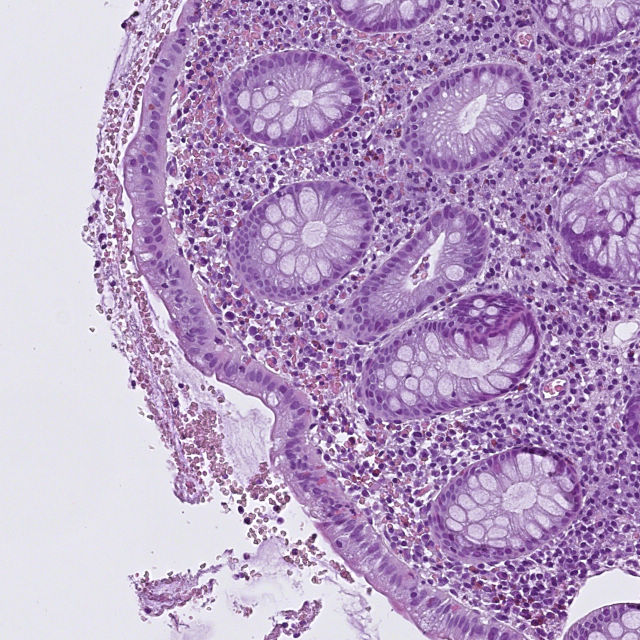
Colonic mucosa, H&E; the field is about 0.6 mm wide.
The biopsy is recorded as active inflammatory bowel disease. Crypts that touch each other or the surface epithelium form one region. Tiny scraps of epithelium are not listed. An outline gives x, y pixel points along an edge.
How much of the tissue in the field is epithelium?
About 40%.
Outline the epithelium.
(188, 0) (175, 23) (176, 29) (162, 34) (156, 62) (143, 91) (139, 126) (122, 160) (123, 185) (133, 220) (131, 254) (138, 273) (163, 303) (187, 361) (204, 375) (214, 376) (244, 395) (257, 398) (273, 413) (271, 463) (307, 510) (319, 533) (357, 576) (431, 639) (528, 639) (508, 627) (487, 623) (477, 612) (446, 593) (423, 585) (398, 561) (328, 476) (308, 442) (312, 407) (307, 396) (258, 362) (234, 351) (213, 328) (196, 283) (178, 253) (165, 213) (168, 114) (192, 35) (208, 0)
(347, 65) (329, 55) (303, 50) (252, 58) (225, 86) (223, 103) (230, 122) (252, 141) (272, 148) (308, 146) (327, 138) (362, 104) (360, 82)
(331, 1) (337, 15) (348, 25) (368, 34) (381, 34) (417, 27) (431, 18) (445, 0)
(523, 71) (512, 64) (489, 63) (436, 81) (407, 113) (404, 148) (444, 174) (489, 163) (521, 134) (533, 108) (533, 88); excluding (486, 95) (487, 96) (486, 104) (483, 110) (476, 118) (476, 123) (474, 127) (468, 132) (462, 133) (460, 113) (479, 96)
(534, 0) (550, 32) (578, 50) (612, 41) (639, 24) (639, 0)
(639, 78) (623, 94) (624, 124) (639, 140)
(364, 194) (335, 181) (305, 181) (242, 216) (226, 243) (239, 291) (297, 303) (331, 287) (369, 248) (374, 220)
(479, 218) (459, 206) (435, 213) (356, 293) (343, 315) (346, 333) (372, 339) (473, 281) (489, 248)
(606, 150) (586, 162) (559, 197) (561, 237) (590, 274) (639, 286) (639, 157)
(541, 333) (510, 293) (470, 295) (443, 318) (421, 321) (377, 348) (355, 395) (398, 421) (475, 407) (516, 388) (539, 353)
(574, 465) (557, 452) (517, 446) (479, 461) (454, 478) (433, 502) (430, 522) (448, 555) (470, 563) (493, 564) (530, 553) (577, 516) (583, 496); excluding (535, 488) (538, 499) (520, 513) (500, 509) (494, 514) (489, 514) (479, 519) (473, 519) (471, 517) (473, 509) (488, 507) (496, 499) (503, 496) (511, 486) (516, 484) (531, 484)
(639, 391) (626, 406) (624, 419) (629, 436) (639, 448)
(639, 603) (618, 603) (592, 611) (578, 620) (563, 639) (639, 639)